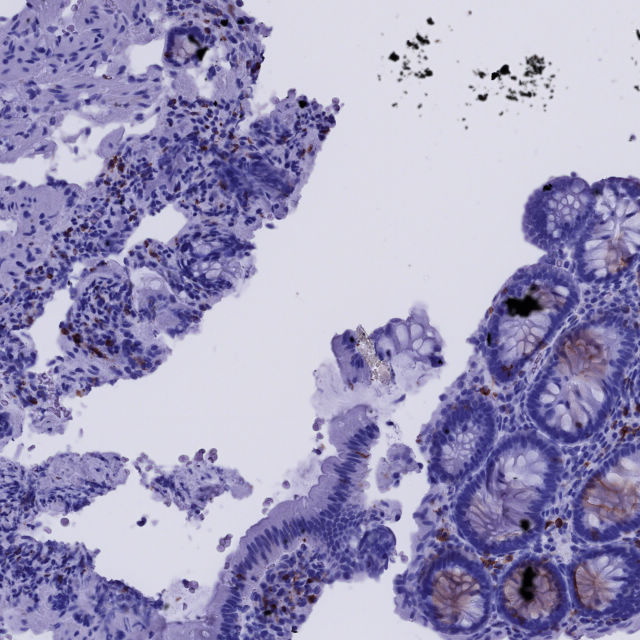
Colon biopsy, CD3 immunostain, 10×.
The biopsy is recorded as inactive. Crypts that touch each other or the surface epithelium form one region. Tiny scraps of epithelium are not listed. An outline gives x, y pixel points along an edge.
Epithelium:
196,25 181,25 167,34 165,61 169,67 182,74 199,66 214,47 213,38
190,239 180,247 178,258 187,277 202,289 226,297 255,277 259,249 255,242 216,231
538,190 523,219 526,237 545,251 572,248 576,271 588,283 617,281 639,258 637,180 589,183 564,176
137,278 133,303 141,329 147,337 178,343 202,330 205,322 203,313 191,303 175,296 166,280 152,273
335,330 328,340 328,345 342,382 355,388 370,385 372,369 360,347 357,329 346,327 340,331
412,309 405,316 389,319 370,337 378,358 390,358 405,366 427,385 447,368 448,343 429,312
565,273 533,265 501,290 489,316 485,350 488,369 499,381 516,379 573,312 579,292
607,311 558,339 527,398 530,417 551,437 575,443 604,426 636,351 633,321
424,458 406,442 390,444 377,462 377,498 369,501 366,489 380,422 366,403 344,407 331,420 333,452 321,463 315,484 246,532 225,559 198,616 157,623 153,639 239,639 249,590 269,564 302,542 314,544 316,558 327,558 350,576 382,573 399,542 396,526 407,515 405,505 390,493 424,470
470,397 446,406 425,426 431,431 430,468 441,480 465,486 454,506 453,519 459,533 486,554 510,553 527,546 543,530 544,512 559,486 562,460 557,449 535,433 515,434 498,445 484,469 468,483 467,477 484,459 498,427 491,403
639,442 614,452 578,491 572,503 577,535 608,541 639,530
451,551 421,569 420,593 410,595 403,607 408,617 425,617 441,635 467,639 489,620 491,582 476,562
535,555 514,563 501,578 497,590 497,606 501,614 512,624 525,629 529,637 558,628 569,610 566,583 560,570
573,559 567,573 571,595 581,614 602,618 634,616 639,611 638,551 607,545
Epithelium makes up about 35% of the tissue, in 14 regions, 5 cut by the border.